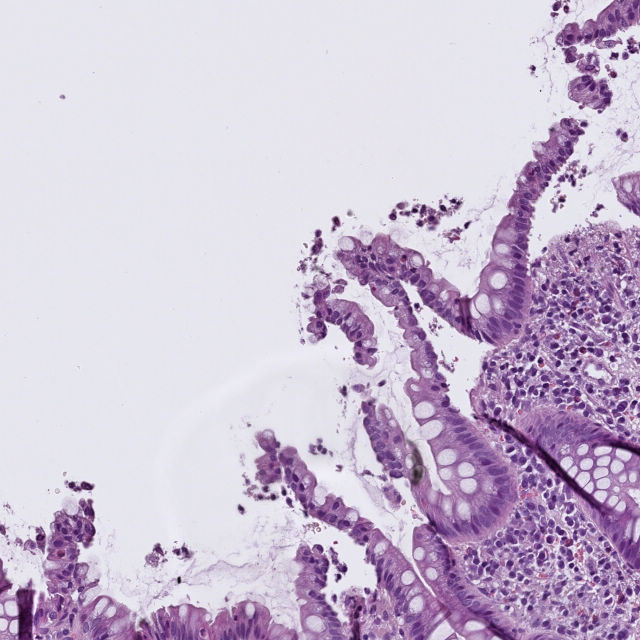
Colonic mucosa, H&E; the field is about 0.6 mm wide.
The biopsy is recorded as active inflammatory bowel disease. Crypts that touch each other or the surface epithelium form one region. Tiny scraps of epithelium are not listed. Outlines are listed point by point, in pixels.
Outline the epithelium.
(570, 118) (550, 129) (549, 138) (540, 143) (518, 177) (508, 213) (496, 229) (489, 262) (472, 296) (437, 277) (420, 252) (386, 234) (368, 242) (345, 237) (335, 254) (350, 277) (390, 310) (410, 349) (410, 368) (416, 375) (404, 387) (415, 421) (421, 427) (440, 426) (427, 440) (437, 483) (430, 477) (419, 446) (391, 409) (373, 399) (361, 405) (363, 427) (376, 458) (393, 479) (406, 481) (425, 518) (414, 530) (411, 556) (340, 497) (329, 492) (320, 500) (321, 486) (294, 448) (283, 447) (272, 436) (257, 439) (262, 450) (256, 465) (261, 482) (285, 484) (310, 515) (346, 533) (365, 549) (376, 582) (394, 606) (402, 639) (432, 639) (444, 623) (449, 631) (435, 639) (564, 639) (525, 634) (470, 583) (451, 549) (497, 530) (512, 509) (518, 488) (506, 461) (451, 402) (438, 355) (403, 284) (414, 286) (425, 305) (473, 340) (497, 348) (514, 339) (532, 308) (529, 241) (535, 204) (573, 154) (582, 134)
(639, 0) (613, 0) (595, 18) (568, 24) (556, 35) (555, 43) (562, 50) (564, 62) (573, 65) (579, 73) (570, 82) (569, 93) (582, 107) (602, 111) (610, 105) (613, 95) (607, 84) (597, 79) (601, 69) (597, 51) (611, 50) (620, 41) (615, 38) (618, 31) (639, 26)
(620, 176) (612, 183) (612, 186) (619, 202) (626, 209) (639, 218) (639, 170)
(319, 290) (313, 297) (314, 313) (307, 330) (322, 340) (327, 335) (329, 324) (337, 326) (353, 344) (356, 361) (364, 366) (373, 366) (378, 340) (372, 320) (359, 303) (334, 298) (328, 287)
(0, 557) (0, 639) (34, 639) (34, 630) (42, 624) (67, 619) (77, 621) (85, 639) (349, 639) (323, 591) (330, 563) (317, 544) (301, 546) (294, 558) (297, 626) (278, 621) (268, 608) (249, 599) (217, 614) (181, 603) (137, 619) (108, 595) (92, 596) (99, 581) (90, 578) (89, 566) (79, 560) (79, 542) (96, 533) (96, 514) (85, 500) (74, 512) (63, 509) (55, 515) (46, 549) (45, 591) (14, 590)
(523, 418) (519, 438) (586, 505) (621, 556) (639, 572) (639, 505) (629, 493) (639, 491) (639, 446) (565, 411) (545, 409)
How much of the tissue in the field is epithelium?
About 50%.